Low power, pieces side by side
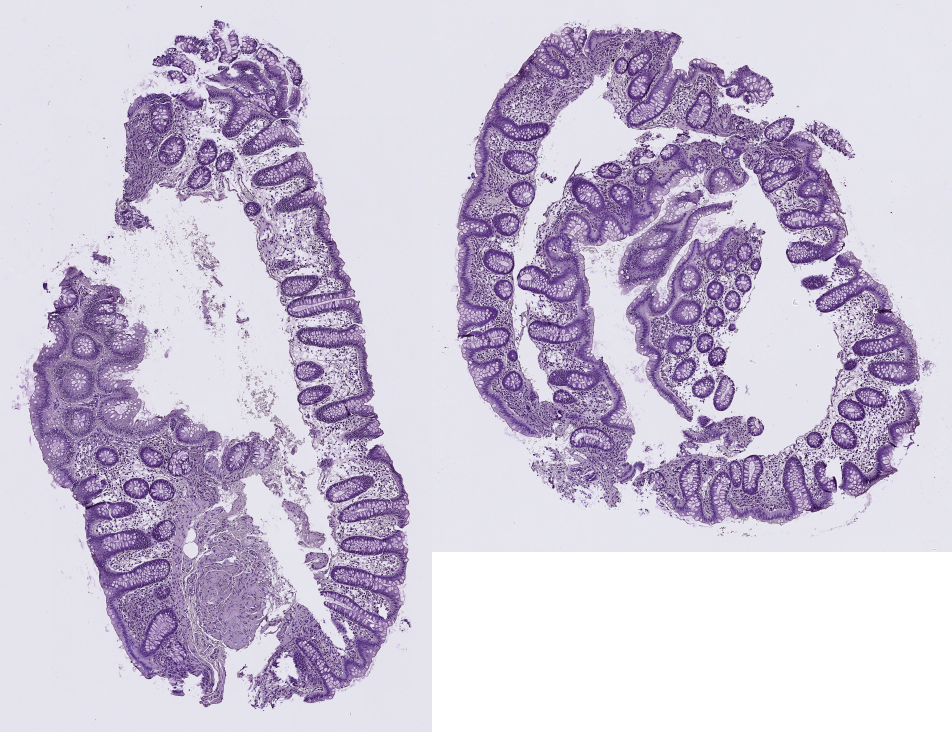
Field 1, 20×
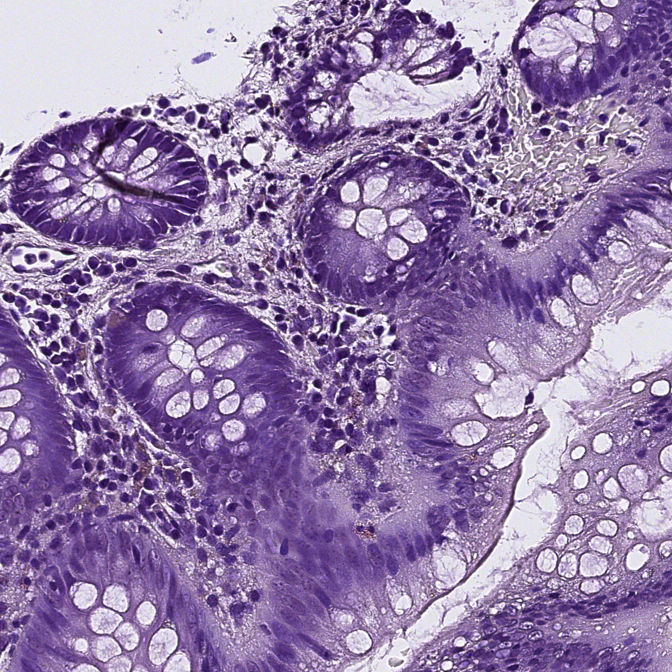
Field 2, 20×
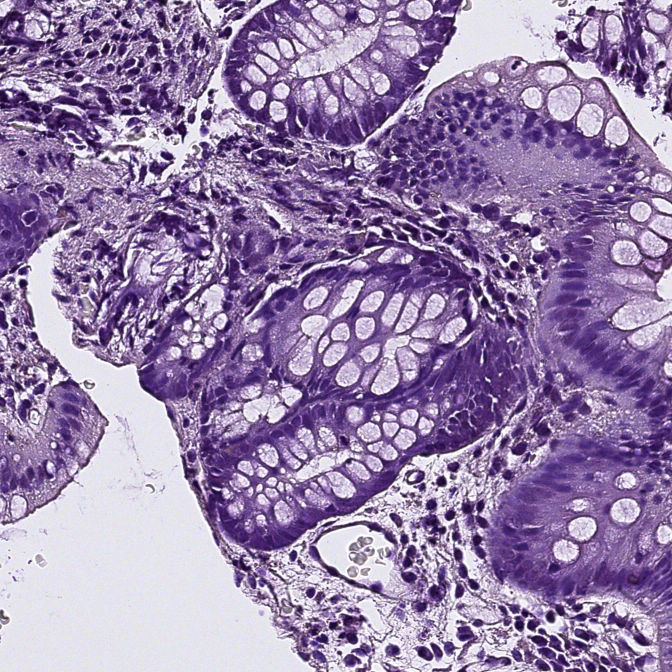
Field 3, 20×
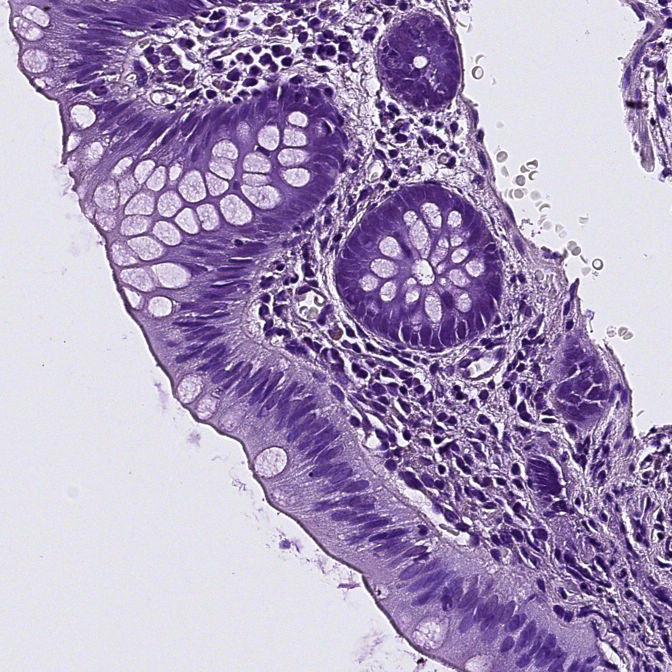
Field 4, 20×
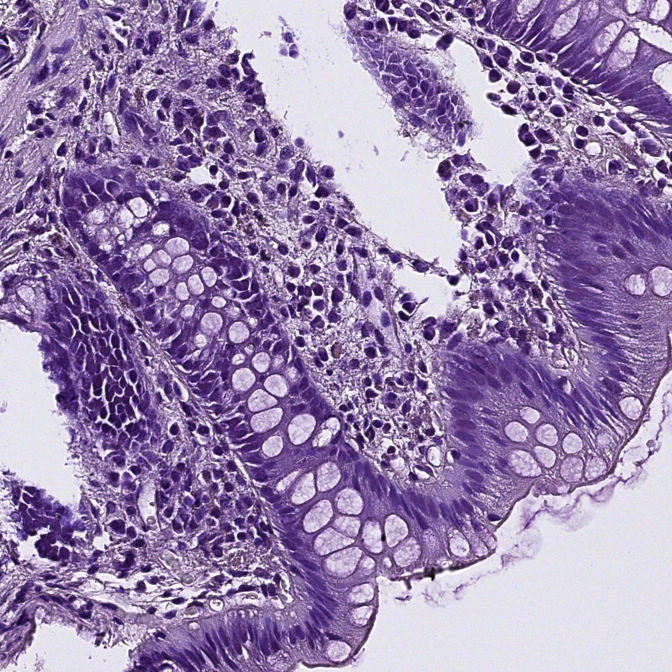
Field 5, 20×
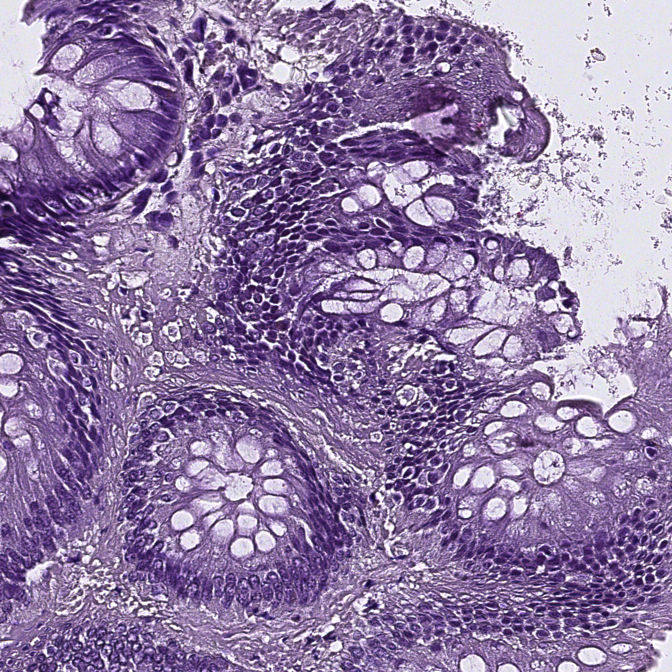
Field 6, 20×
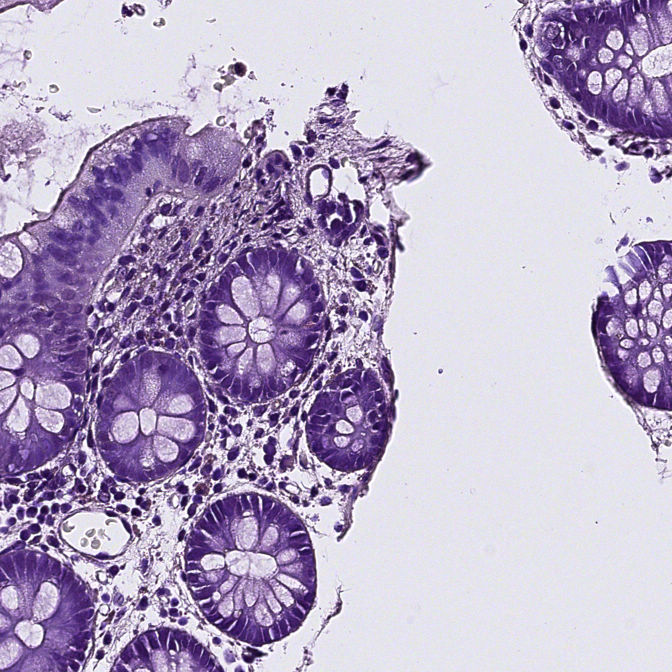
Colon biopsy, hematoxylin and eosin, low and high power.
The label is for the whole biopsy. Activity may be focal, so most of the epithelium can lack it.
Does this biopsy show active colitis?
Inactive: the epithelium is free of neutrophils.